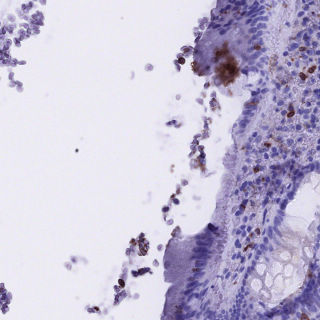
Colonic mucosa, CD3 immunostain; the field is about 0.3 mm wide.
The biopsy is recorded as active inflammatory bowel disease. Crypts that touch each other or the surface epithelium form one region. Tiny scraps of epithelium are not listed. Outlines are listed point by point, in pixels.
Epithelium makes up about 40% of the tissue, in 1 region, 1 cut by the border.
Epithelium:
216,0 191,66 201,75 216,72 230,85 244,77 241,87 250,97 243,104 232,129 233,143 222,159 226,171 212,220 197,234 173,241 166,248 163,264 169,286 162,319 307,319 319,312 319,218 317,226 308,228 310,237 294,232 284,219 286,206 297,190 310,181 313,172 319,174 319,160 292,176 290,188 242,278 235,283 220,283 215,278 229,238 229,191 244,139 262,108 274,65 275,27 271,18 281,1; excluding 272,259 285,265 292,264 302,269 305,274 302,286 295,293 275,303 271,302 271,292 265,285 266,274 272,265